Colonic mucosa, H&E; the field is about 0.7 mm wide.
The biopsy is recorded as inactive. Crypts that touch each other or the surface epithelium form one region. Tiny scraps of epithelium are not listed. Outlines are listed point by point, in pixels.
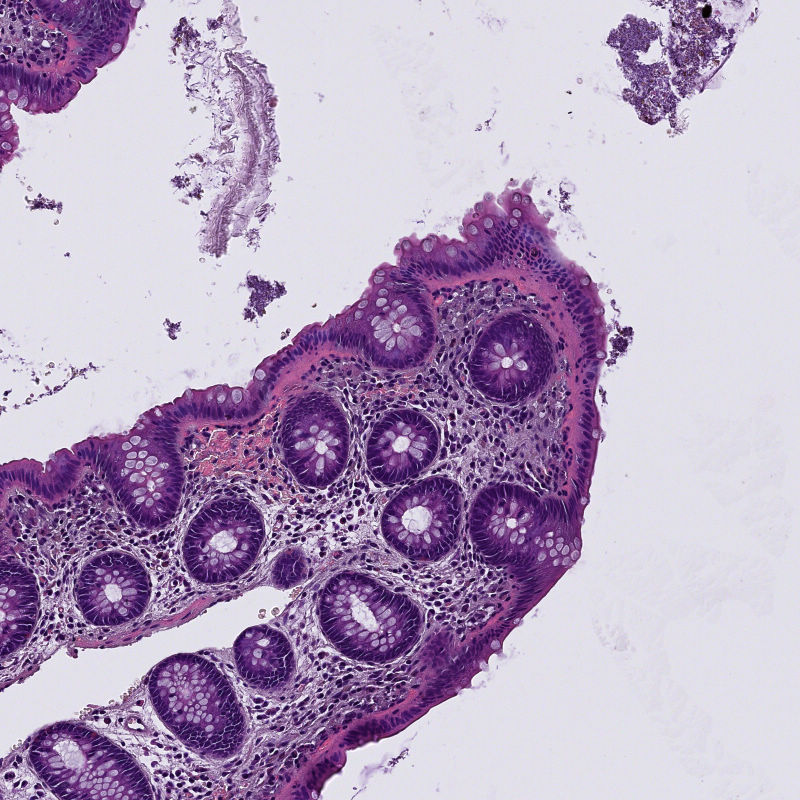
Epithelium:
145,0 31,0 69,37 70,48 63,64 46,71 0,64 0,171 19,143 11,106 33,114 64,108 99,69 122,54
521,190 479,203 465,219 459,238 405,238 395,248 396,261 372,274 356,303 325,322 306,326 267,357 247,385 190,389 147,411 126,434 89,437 45,462 0,464 0,518 12,493 51,502 64,497 85,471 92,471 138,525 156,530 173,520 185,483 181,438 191,427 257,417 324,355 358,356 389,372 418,368 438,337 432,301 436,286 511,275 554,304 572,361 569,481 558,495 550,496 511,483 494,484 479,493 470,510 474,546 486,562 510,577 508,604 475,634 460,636 445,629 432,635 420,656 417,691 397,709 358,721 275,799 320,799 326,783 343,770 348,751 404,731 446,702 448,687 468,687 581,556 582,526 603,437 597,395 608,360 606,312 591,277 558,248 547,219
507,312 478,339 468,369 473,384 486,396 517,404 551,382 556,350 550,333 535,317
241,497 209,503 184,535 183,560 190,575 201,583 214,586 237,579 250,569 262,549 264,518 254,504
310,389 288,399 281,418 280,440 284,462 297,480 324,489 346,468 351,437 346,416 336,400
413,409 389,412 374,427 366,445 371,472 387,485 416,476 436,458 440,436 434,425
444,476 431,477 406,488 382,513 383,537 410,560 442,561 460,538 463,496 457,483
11,556 0,559 0,661 11,658 26,645 35,629 41,602 35,577
129,552 109,551 84,565 74,593 89,623 101,628 126,626 146,611 152,594 150,576
247,628 233,647 233,661 239,674 265,694 284,691 297,670 291,643 283,633 268,625
298,548 287,549 282,552 270,571 271,582 278,589 291,589 299,585 307,576 308,561 305,554
335,575 320,594 317,615 324,635 341,654 383,664 418,641 423,617 409,597 362,572
33,738 29,762 58,799 155,799 134,756 88,725 60,721
160,662 149,675 148,691 162,723 202,757 220,761 238,754 248,736 248,723 229,679 212,662 194,653 178,653
Epithelium makes up about 45% of the tissue, in 14 regions, 4 cut by the border.